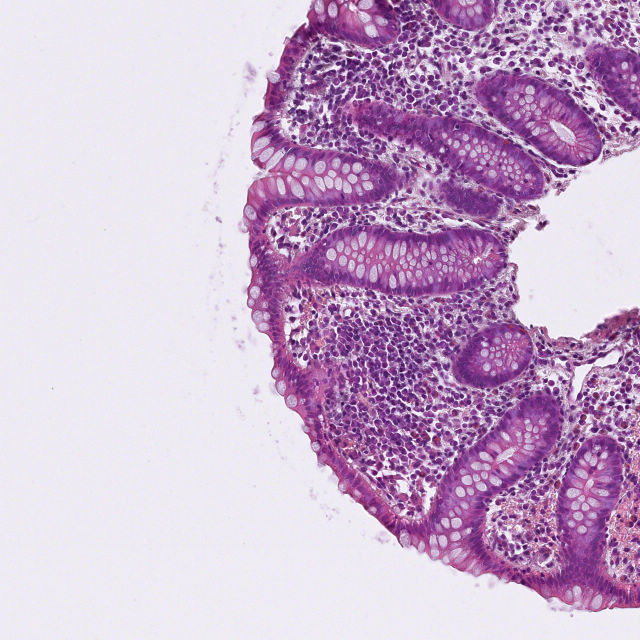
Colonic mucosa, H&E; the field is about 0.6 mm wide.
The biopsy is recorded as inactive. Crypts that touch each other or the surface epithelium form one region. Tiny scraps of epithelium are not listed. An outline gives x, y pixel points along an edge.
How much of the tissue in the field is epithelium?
About 45%.
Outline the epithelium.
(313, 1) (307, 21) (289, 39) (268, 77) (264, 108) (253, 120) (251, 157) (263, 175) (247, 193) (242, 218) (251, 272) (246, 304) (256, 328) (270, 340) (276, 390) (301, 418) (317, 463) (331, 469) (341, 493) (401, 545) (474, 577) (490, 574) (579, 611) (638, 609) (639, 581) (619, 581) (606, 562) (608, 522) (624, 478) (622, 448) (608, 436) (590, 438) (567, 468) (555, 509) (559, 555) (550, 570) (529, 572) (511, 566) (486, 543) (492, 501) (537, 468) (560, 436) (563, 421) (554, 399) (537, 394) (509, 410) (454, 462) (429, 511) (419, 518) (394, 510) (328, 441) (311, 373) (291, 356) (283, 306) (292, 287) (355, 287) (411, 298) (459, 293) (497, 278) (509, 254) (499, 238) (469, 226) (420, 234) (354, 225) (333, 232) (295, 259) (274, 248) (268, 225) (279, 210) (367, 205) (388, 196) (401, 180) (383, 162) (300, 146) (283, 131) (282, 113) (296, 67) (315, 42) (341, 39) (372, 49) (390, 43) (399, 31) (387, 0)
(355, 112) (360, 127) (417, 147) (507, 198) (530, 201) (543, 191) (545, 177) (536, 161) (515, 143) (457, 117) (421, 116) (383, 103) (363, 104)
(428, 0) (445, 20) (461, 29) (480, 30) (493, 17) (492, 0)
(479, 83) (476, 96) (482, 106) (547, 158) (578, 168) (599, 157) (604, 144) (596, 125) (564, 91) (536, 77) (494, 73)
(589, 56) (589, 68) (597, 81) (623, 109) (639, 120) (639, 56) (615, 48) (604, 48)
(440, 185) (441, 197) (448, 205) (462, 213) (489, 219) (499, 210) (500, 201) (480, 189) (466, 186) (455, 177)
(527, 330) (513, 323) (497, 323) (484, 329) (458, 356) (453, 366) (455, 377) (466, 385) (484, 389) (520, 376) (535, 353)